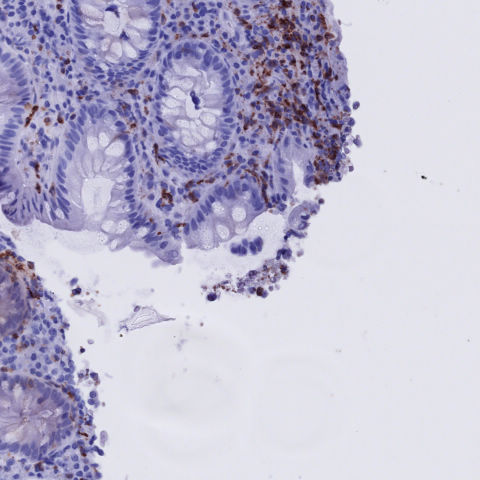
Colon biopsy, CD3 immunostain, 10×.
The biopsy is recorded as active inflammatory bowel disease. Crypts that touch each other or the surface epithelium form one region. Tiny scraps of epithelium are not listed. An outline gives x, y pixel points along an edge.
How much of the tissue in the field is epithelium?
About 40%.
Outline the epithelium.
0,40 0,211 6,220 99,234 116,250 141,252 159,265 180,263 183,245 213,249 238,238 229,249 242,258 264,249 264,237 249,230 267,210 265,194 240,180 211,190 181,221 164,223 139,189 126,123 101,104 82,106 66,127 50,185 26,182 17,156 33,112 32,82
69,0 80,61 102,86 134,73 154,51 166,23 161,0
187,42 163,60 152,114 172,167 182,175 202,175 228,151 237,128 237,98 231,71 201,42
295,138 286,140 277,152 275,162 279,199 284,203 292,200 296,193 296,171 298,169 303,172 309,170 309,155
0,375 0,452 38,460 73,436 75,411 62,393 36,379
0,268 0,338 15,332 28,319 29,305 18,278